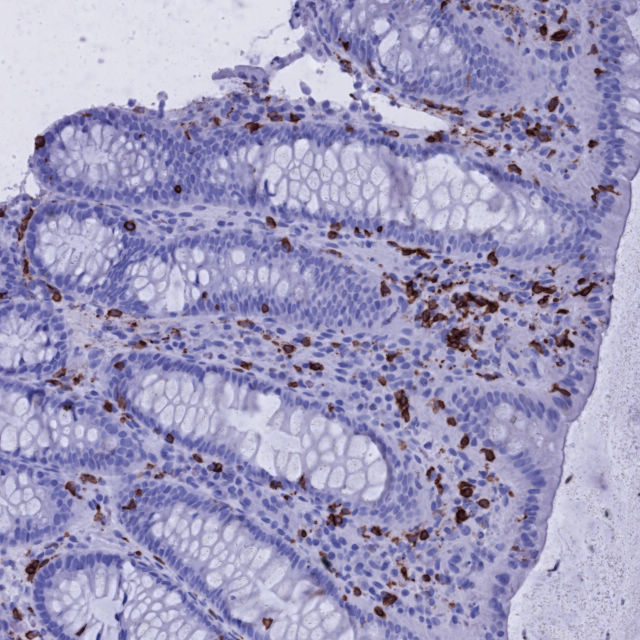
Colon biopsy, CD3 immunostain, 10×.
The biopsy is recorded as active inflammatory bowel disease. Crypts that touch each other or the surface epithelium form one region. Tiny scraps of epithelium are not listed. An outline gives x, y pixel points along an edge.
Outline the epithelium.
639,0 587,2 592,42 577,69 590,154 574,177 466,143 351,123 212,131 110,105 67,115 37,139 34,176 56,194 145,210 260,212 456,258 546,268 571,288 572,347 546,386 445,388 446,403 513,487 509,551 487,577 474,621 426,630 353,600 290,543 184,485 132,481 115,491 125,533 246,639 512,639 513,600 547,548 569,435 598,388 639,176 639,39 629,24
311,0 326,39 405,96 477,110 523,103 538,89 514,43 461,19 445,0
0,241 0,546 24,549 72,529 83,512 69,484 36,464 111,478 137,471 147,454 94,399 20,380 63,369 74,332 51,306 12,299 21,272
26,229 28,258 47,282 144,322 252,318 311,332 373,333 410,310 363,264 282,235 228,229 173,237 74,201 43,205
102,363 98,380 109,398 167,442 361,524 422,527 425,486 415,468 329,400 157,350 122,351
32,586 40,624 53,639 240,639 156,568 117,552 60,555
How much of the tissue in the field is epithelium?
About 60%.